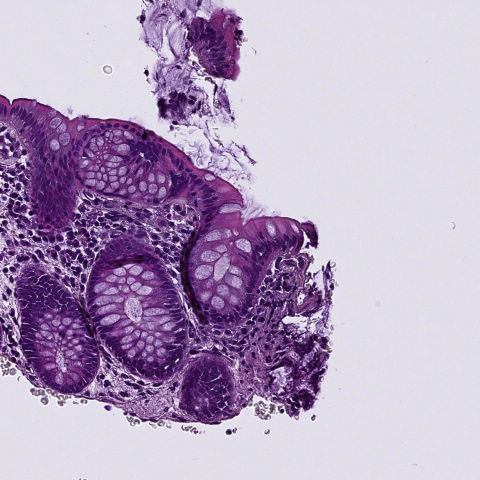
Colonic mucosa, H&E; the field is about 0.4 mm wide.
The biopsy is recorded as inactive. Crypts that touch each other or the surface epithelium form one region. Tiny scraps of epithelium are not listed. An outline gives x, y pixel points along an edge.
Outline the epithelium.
0,95 0,126 24,143 32,205 45,224 66,226 83,192 147,207 176,199 195,203 200,222 183,251 183,285 197,314 214,324 241,323 272,261 307,240 316,242 308,222 247,216 237,188 131,121 70,118 32,99
184,23 184,43 208,74 226,81 236,78 240,70 239,43 243,37 241,19 220,9 209,17 196,17
144,242 120,236 106,245 89,278 87,311 40,264 23,270 15,287 21,349 49,388 73,395 91,384 100,365 98,336 124,367 148,380 166,380 177,370 189,323 166,267
202,357 185,374 181,387 181,406 195,420 210,424 231,416 236,390 231,371 225,362
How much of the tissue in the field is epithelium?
About 50%.